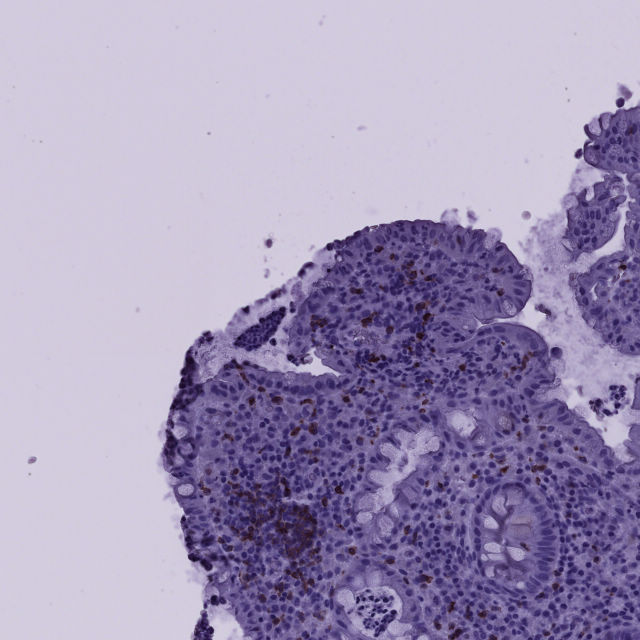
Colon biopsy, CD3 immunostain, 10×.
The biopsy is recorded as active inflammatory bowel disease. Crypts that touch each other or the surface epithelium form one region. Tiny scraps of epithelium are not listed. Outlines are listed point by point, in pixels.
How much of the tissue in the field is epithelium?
About 40%.
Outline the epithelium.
639,104 608,112 583,126 583,161 603,176 565,198 565,223 559,241 571,258 592,255 615,238 622,208 630,200 624,228 627,246 601,254 587,269 572,275 577,305 604,342 622,353 639,353 639,327 619,310 608,292 633,254 639,252
489,230 458,221 397,219 366,225 325,247 335,253 333,264 314,284 315,290 299,306 288,329 287,354 293,362 305,363 308,338 322,306 375,249 429,244 451,257 474,259 487,266 496,281 495,287 470,287 439,312 431,325 437,353 443,357 458,354 499,333 504,341 518,345 530,361 519,397 439,398 429,411 396,422 374,445 348,510 357,554 329,593 329,624 312,639 444,639 433,633 415,592 390,567 385,555 395,547 422,491 438,476 452,447 485,451 512,435 524,419 532,418 560,429 615,474 639,477 639,377 627,437 621,444 610,445 568,405 560,355 524,322 525,309 535,299 526,264; excluding 379,590 386,594 393,608 382,619 372,635 368,635 357,625 356,620 366,593 372,590
331,347 318,347 313,352 328,372 315,375 294,370 269,371 232,361 218,376 203,378 181,389 171,405 163,456 175,480 175,501 183,512 181,525 187,557 198,565 203,600 211,606 227,605 241,629 242,639 269,639 242,587 232,555 216,535 200,489 196,412 203,404 231,405 256,384 297,398 339,392 355,381 358,373 348,357
507,481 487,491 472,514 478,575 495,592 530,597 551,579 557,523 534,489